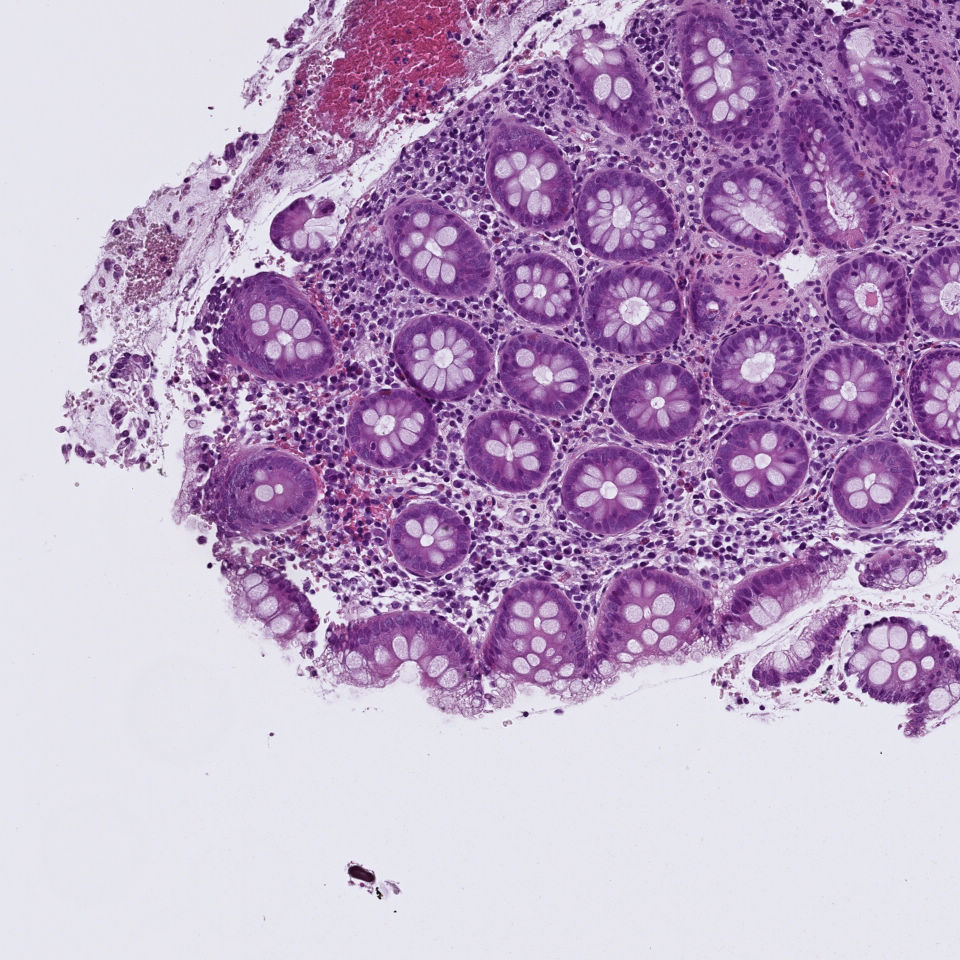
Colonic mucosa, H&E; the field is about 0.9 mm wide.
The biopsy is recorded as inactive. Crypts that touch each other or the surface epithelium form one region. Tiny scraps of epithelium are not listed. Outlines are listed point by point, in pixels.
Epithelium:
504,116 496,121 490,142 487,178 491,192 525,228 543,231 559,226 567,217 573,186 560,151 538,130
576,30 565,66 579,94 614,131 638,133 648,126 654,105 630,50 602,24
698,1 679,29 686,101 707,133 738,147 770,128 775,87 765,63 726,13
791,100 780,115 780,146 809,230 818,243 840,253 868,245 883,210 866,174 817,100
850,24 840,33 834,56 848,106 889,158 897,178 917,193 929,193 936,183 938,148 918,82 885,26
328,199 309,195 295,200 280,212 270,229 276,248 302,263 327,258 333,251 333,242 321,231 310,230 309,224 334,215 335,205
388,213 384,236 414,284 435,295 462,297 490,281 490,255 459,216 424,199 409,199
515,259 504,278 504,293 511,307 534,323 556,327 568,322 580,302 571,271 545,253
586,183 577,203 576,222 587,250 607,261 634,261 657,256 674,242 676,215 670,200 652,180 629,171 606,169
718,173 703,197 703,216 709,226 753,252 773,257 788,249 799,221 785,185 759,168 734,167
959,245 925,258 910,288 903,268 889,256 869,253 848,261 832,274 827,287 835,322 861,341 887,344 903,335 911,312 930,335 959,339
150,357 147,354 141,356 125,352 114,364 107,383 116,386 141,374 148,367
331,336 314,308 284,276 261,272 242,281 221,277 210,287 193,322 197,331 214,338 214,348 205,355 205,362 190,365 191,382 198,388 212,386 228,366 274,381 306,381 330,366 335,354
468,324 430,315 400,331 393,356 416,392 381,390 355,404 347,436 362,460 384,469 408,465 431,446 438,432 430,406 420,396 457,402 481,385 491,358 483,338
506,345 499,376 516,401 551,417 568,414 585,401 591,375 573,347 536,333 523,333
652,267 618,267 597,278 585,319 595,344 630,356 662,349 679,337 685,323 682,298 674,282
639,367 622,377 612,393 615,418 634,436 655,444 688,435 703,409 693,377 672,363
698,273 695,276 688,306 693,326 707,333 725,321 729,313 730,299 726,287
796,330 761,325 725,341 711,365 718,393 734,405 751,409 783,399 793,389 805,360 805,342; excluding 772,354 774,356 773,370 765,378 759,381 752,381 743,376 742,367 747,360 752,359 756,354 760,353
854,345 837,346 826,352 808,374 804,395 807,410 815,421 836,434 854,434 872,426 884,415 894,396 893,380 881,358
942,349 926,354 911,373 912,415 934,443 959,448 959,352
171,514 181,521 206,512 224,533 247,538 298,521 316,500 319,482 307,465 269,448 247,448 221,459 192,436 185,442 187,469
425,502 411,507 394,522 391,547 403,567 432,576 462,562 469,549 470,532 454,512
494,411 469,428 465,455 473,470 499,490 529,491 550,470 554,451 549,437 524,416
600,447 588,451 569,468 562,486 562,502 580,526 614,536 636,527 658,505 660,482 652,465 637,452
740,424 725,438 713,462 717,483 728,498 745,508 778,506 799,489 806,475 810,455 805,440 785,424
888,440 857,446 837,469 832,497 840,514 854,525 871,528 884,524 914,493 913,462 901,446
225,559 220,571 231,582 235,616 258,620 281,644 300,642 312,650 319,619 307,597 267,564
852,555 819,541 799,561 760,571 717,600 668,574 629,570 609,589 591,632 556,587 527,580 504,596 477,649 450,623 398,611 331,626 312,667 336,685 373,687 414,662 432,705 454,715 509,708 531,686 585,702 642,663 699,642 717,655 752,640 840,579
855,606 830,606 815,616 787,650 766,655 754,667 752,677 765,688 804,682 834,652
884,617 858,634 844,669 873,699 908,705 906,729 916,736 959,701 959,652 910,619
948,554 934,545 889,549 864,561 859,581 867,588 884,592 903,586 913,587 925,578 929,567 942,563
Epithelium makes up about 45% of the tissue, in 32 regions, 4 cut by the border.